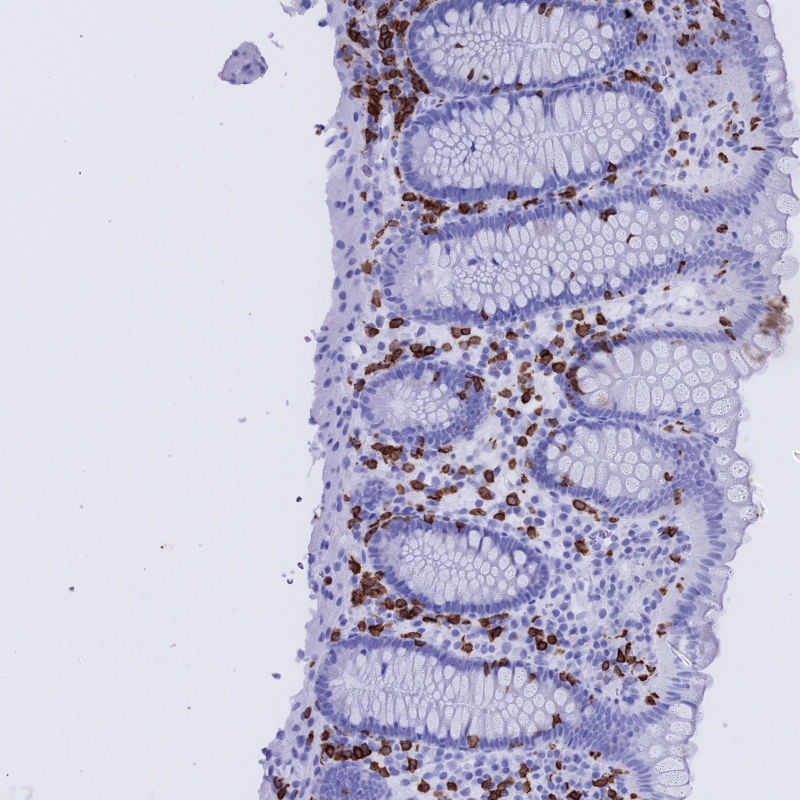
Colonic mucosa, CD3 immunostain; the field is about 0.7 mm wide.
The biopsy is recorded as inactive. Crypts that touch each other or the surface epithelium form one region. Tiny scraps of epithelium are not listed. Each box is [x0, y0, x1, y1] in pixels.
Epithelium:
[312, 0, 799, 799]
[359, 362, 487, 451]
[361, 477, 396, 511]
[367, 516, 551, 618]
[314, 762, 393, 799]
Epithelium makes up about 60% of the tissue, in 5 regions, 2 cut by the border.